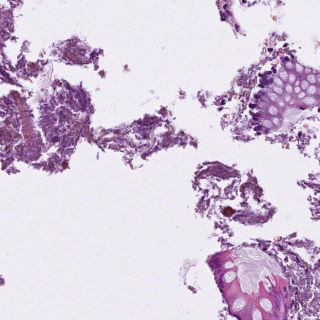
Colonic mucosa, H&E; the field is about 0.3 mm wide.
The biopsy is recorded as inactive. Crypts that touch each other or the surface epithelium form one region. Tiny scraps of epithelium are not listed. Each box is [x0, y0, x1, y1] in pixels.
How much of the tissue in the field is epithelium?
About 15%.
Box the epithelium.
[250, 55, 319, 135]
[208, 249, 298, 319]